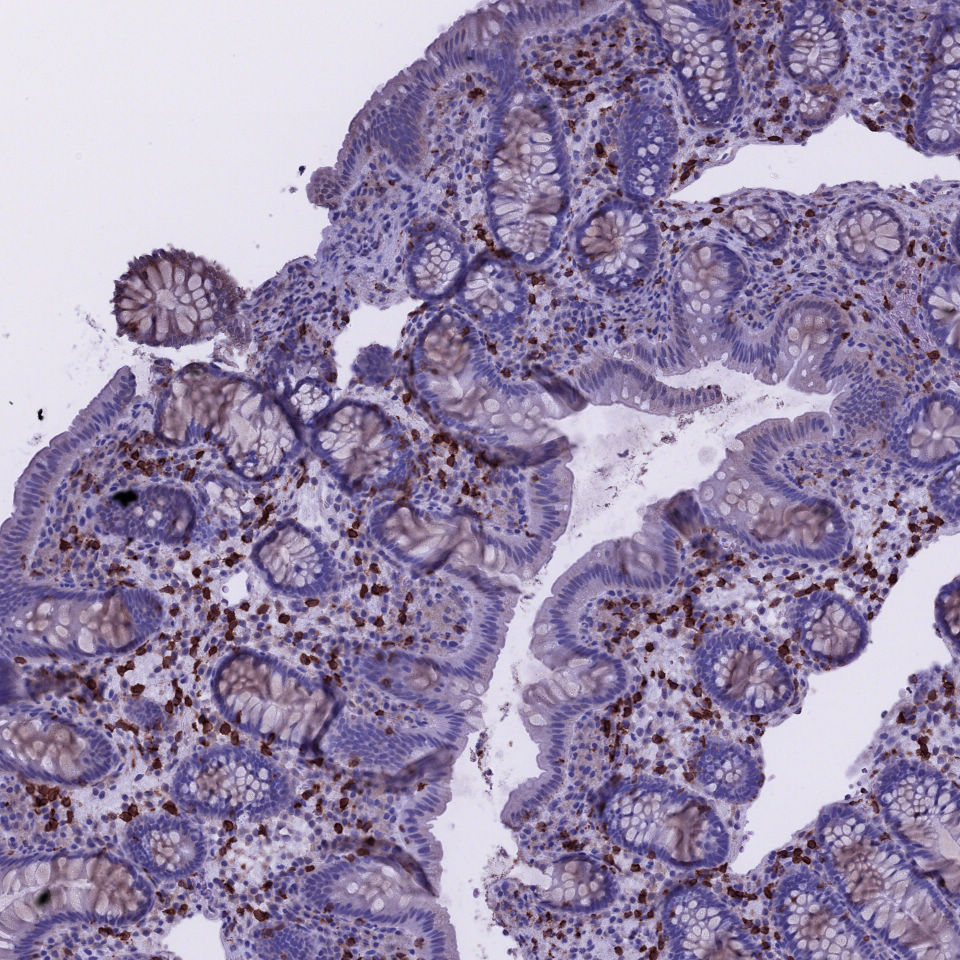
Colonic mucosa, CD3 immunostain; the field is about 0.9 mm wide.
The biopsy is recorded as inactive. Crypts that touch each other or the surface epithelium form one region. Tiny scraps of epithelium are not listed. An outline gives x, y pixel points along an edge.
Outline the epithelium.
(622, 0) (497, 0) (469, 13) (355, 116) (335, 163) (312, 175) (306, 188) (311, 203) (339, 208) (367, 160) (380, 151) (390, 154) (400, 175) (418, 174) (427, 154) (423, 123) (430, 104) (458, 74) (480, 72) (492, 96) (484, 148) (487, 223) (504, 256) (528, 269) (540, 266) (558, 249) (570, 159) (552, 98) (524, 73) (519, 46) (533, 32) (568, 26)
(655, 97) (635, 99) (616, 132) (622, 194) (605, 198) (574, 229) (579, 267) (609, 298) (636, 291) (657, 264) (660, 233) (651, 210) (669, 187) (680, 130) (673, 112)
(627, 0) (654, 32) (695, 119) (706, 128) (725, 125) (741, 96) (729, 22) (733, 0)
(789, 0) (778, 52) (793, 81) (795, 114) (806, 127) (829, 125) (839, 112) (835, 83) (848, 59) (844, 11) (836, 0)
(956, 14) (941, 17) (929, 31) (929, 71) (916, 111) (915, 132) (921, 145) (935, 155) (959, 152) (959, 16)
(116, 283) (118, 336) (152, 347) (213, 341) (215, 360) (240, 363) (250, 344) (250, 328) (237, 307) (238, 288) (206, 260) (182, 250) (158, 250) (139, 259)
(957, 397) (935, 391) (904, 410) (896, 378) (867, 353) (847, 346) (855, 333) (827, 298) (799, 299) (764, 334) (751, 334) (735, 314) (744, 262) (707, 239) (683, 255) (673, 274) (666, 341) (652, 344) (641, 337) (621, 345) (614, 357) (585, 363) (565, 377) (511, 383) (495, 370) (472, 325) (451, 309) (441, 311) (408, 356) (406, 377) (422, 412) (442, 429) (482, 438) (531, 474) (530, 523) (516, 538) (491, 533) (466, 506) (441, 511) (398, 501) (370, 520) (376, 541) (423, 572) (444, 571) (474, 594) (471, 636) (457, 656) (377, 651) (361, 665) (368, 681) (425, 712) (434, 724) (397, 729) (382, 715) (348, 715) (327, 677) (300, 673) (248, 648) (225, 657) (211, 681) (221, 714) (246, 734) (314, 761) (342, 761) (416, 783) (399, 813) (408, 849) (369, 839) (356, 855) (308, 876) (305, 898) (328, 913) (397, 926) (414, 940) (419, 959) (460, 959) (456, 930) (439, 902) (444, 852) (434, 822) (452, 798) (455, 765) (469, 736) (483, 723) (483, 699) (516, 613) (519, 586) (551, 560) (568, 525) (574, 452) (556, 422) (589, 405) (661, 416) (711, 409) (724, 400) (718, 383) (675, 387) (660, 379) (715, 362) (767, 385) (784, 383) (831, 398) (827, 411) (771, 418) (743, 431) (698, 488) (645, 503) (636, 533) (596, 545) (558, 578) (536, 611) (529, 645) (548, 673) (527, 686) (518, 710) (538, 750) (539, 774) (508, 795) (501, 813) (507, 828) (534, 821) (551, 806) (564, 783) (577, 718) (614, 701) (627, 687) (629, 674) (619, 657) (580, 639) (577, 618) (586, 601) (610, 589) (667, 588) (685, 543) (705, 532) (766, 556) (824, 562) (837, 557) (851, 540) (840, 508) (795, 488) (775, 468) (787, 450) (805, 443) (875, 443) (916, 470) (943, 467) (929, 484) (929, 502) (951, 522) (959, 521)
(419, 222) (405, 264) (415, 294) (431, 303) (454, 298) (481, 327) (501, 336) (521, 327) (531, 302) (523, 277) (485, 253) (470, 260) (459, 235) (443, 222)
(726, 211) (724, 225) (759, 250) (776, 251) (788, 240) (790, 225) (787, 217) (778, 207) (764, 200) (743, 201)
(861, 203) (845, 212) (835, 225) (838, 251) (853, 267) (884, 269) (901, 256) (906, 246) (905, 222) (883, 203)
(127, 366) (31, 460) (14, 488) (13, 511) (0, 528) (0, 778) (14, 775) (76, 788) (107, 774) (120, 761) (115, 747) (98, 731) (28, 703) (17, 665) (125, 655) (152, 635) (166, 615) (164, 601) (147, 588) (61, 590) (34, 583) (27, 574) (53, 488) (67, 466) (133, 403) (138, 381)
(162, 383) (153, 420) (157, 442) (173, 448) (200, 442) (215, 446) (246, 482) (278, 479) (307, 439) (323, 468) (351, 495) (398, 490) (414, 473) (409, 442) (396, 421) (373, 403) (338, 398) (334, 362) (306, 326) (282, 339) (267, 366) (266, 384) (205, 362) (193, 362)
(372, 346) (358, 359) (355, 372) (362, 382) (372, 386) (382, 386) (389, 382) (395, 374) (394, 359) (391, 351) (386, 347)
(958, 262) (929, 271) (921, 293) (921, 304) (930, 338) (952, 359) (959, 361)
(251, 501) (231, 476) (211, 473) (198, 485) (196, 498) (182, 488) (150, 485) (111, 495) (96, 506) (95, 514) (114, 536) (177, 545) (196, 536) (230, 535) (251, 518)
(277, 523) (252, 551) (265, 583) (286, 597) (315, 598) (330, 592) (337, 583) (337, 571) (326, 543) (292, 519)
(691, 646) (694, 676) (725, 710) (766, 716) (784, 708) (795, 691) (782, 658) (751, 632) (726, 631) (701, 637)
(805, 588) (796, 594) (787, 611) (796, 638) (825, 670) (858, 658) (869, 642) (869, 630) (857, 608) (831, 590)
(959, 577) (946, 584) (935, 600) (935, 617) (957, 655) (959, 655)
(126, 699) (125, 711) (145, 732) (151, 735) (163, 735) (175, 727) (176, 719) (162, 703) (138, 691) (135, 691)
(172, 782) (173, 797) (182, 809) (216, 821) (262, 822) (276, 816) (293, 793) (293, 782) (281, 766) (236, 745) (217, 745) (186, 758)
(704, 740) (688, 760) (689, 772) (698, 788) (729, 806) (755, 800) (763, 785) (763, 770) (756, 760) (729, 739)
(942, 772) (903, 760) (877, 782) (884, 819) (910, 858) (859, 809) (824, 808) (815, 824) (823, 869) (856, 919) (821, 880) (791, 874) (774, 910) (796, 959) (882, 959) (865, 927) (905, 959) (959, 959) (959, 921) (939, 895) (959, 908) (959, 788)
(0, 827) (0, 899) (7, 901) (0, 959) (40, 959) (42, 941) (55, 929) (125, 928) (152, 908) (149, 884) (125, 860) (103, 850) (19, 856)
(122, 830) (123, 844) (131, 858) (163, 879) (190, 877) (205, 863) (207, 839) (190, 821) (165, 814) (145, 814)
(535, 866) (539, 876) (531, 884) (532, 893) (552, 910) (595, 913) (613, 904) (619, 894) (614, 874) (586, 854) (565, 854)
(597, 792) (597, 823) (626, 850) (678, 869) (726, 863) (731, 852) (726, 824) (687, 790) (665, 779) (613, 774)
(663, 894) (661, 920) (671, 959) (765, 959) (762, 944) (744, 921) (711, 892) (682, 882)
(256, 933) (256, 947) (262, 959) (312, 959) (316, 951) (314, 938) (306, 927) (277, 924) (260, 927)
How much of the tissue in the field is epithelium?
About 50%.